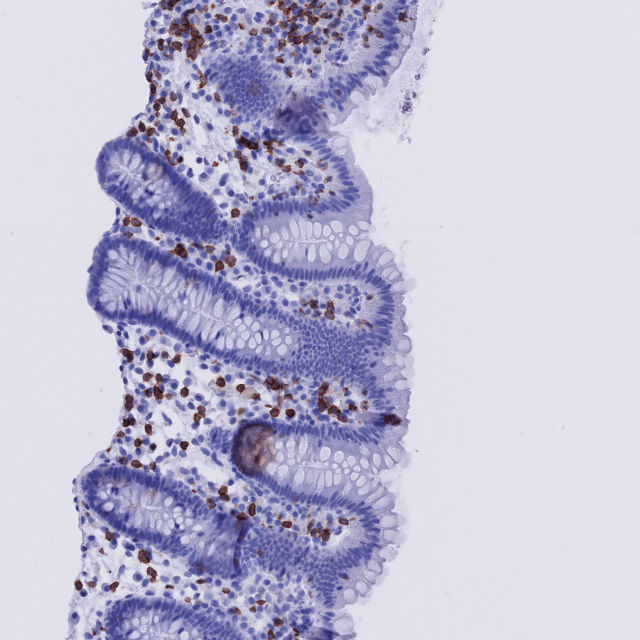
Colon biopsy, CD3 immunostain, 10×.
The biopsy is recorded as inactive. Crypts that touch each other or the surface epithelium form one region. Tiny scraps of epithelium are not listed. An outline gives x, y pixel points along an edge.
Epithelium:
421,0 382,0 360,54 316,83 296,87 253,55 220,56 207,67 231,109 276,124 316,160 330,183 324,196 268,200 232,225 212,198 143,142 118,137 96,161 104,192 151,227 195,242 230,239 269,273 354,283 366,292 358,320 333,324 253,298 138,238 104,241 90,268 87,299 107,320 153,326 240,369 330,380 363,400 363,414 350,425 257,418 235,429 216,428 211,436 234,467 276,495 344,512 349,533 332,548 257,527 171,477 104,466 81,482 104,522 194,572 244,579 262,571 304,582 318,613 308,639 356,639 347,606 372,596 401,539 396,496 382,475 402,460 409,429 406,280 390,250 371,236 373,188 340,127 382,94 403,64
107,615 111,639 250,639 225,620 176,600 133,597 118,601
Epithelium makes up about 55% of the tissue, in 2 regions, 2 cut by the border.